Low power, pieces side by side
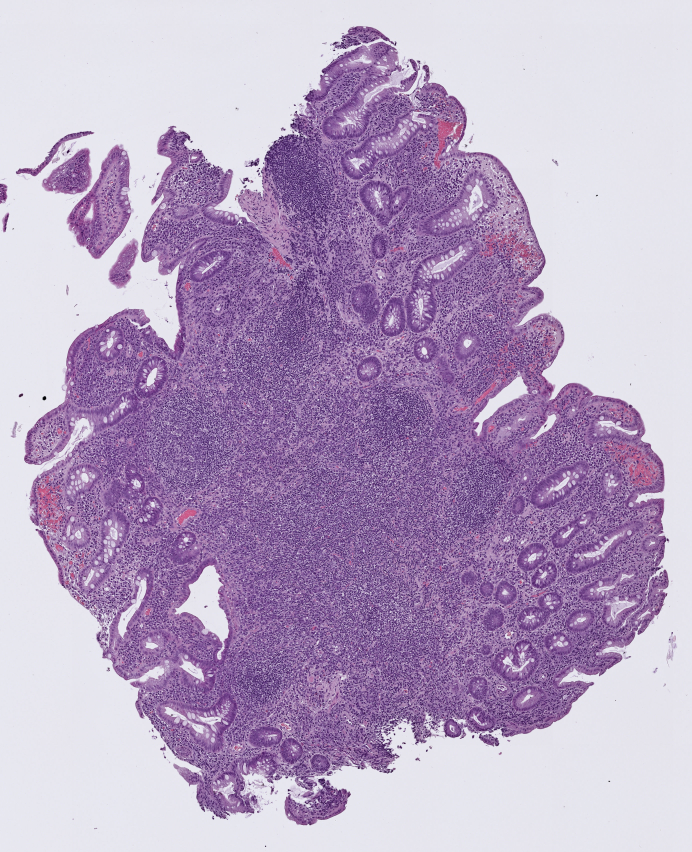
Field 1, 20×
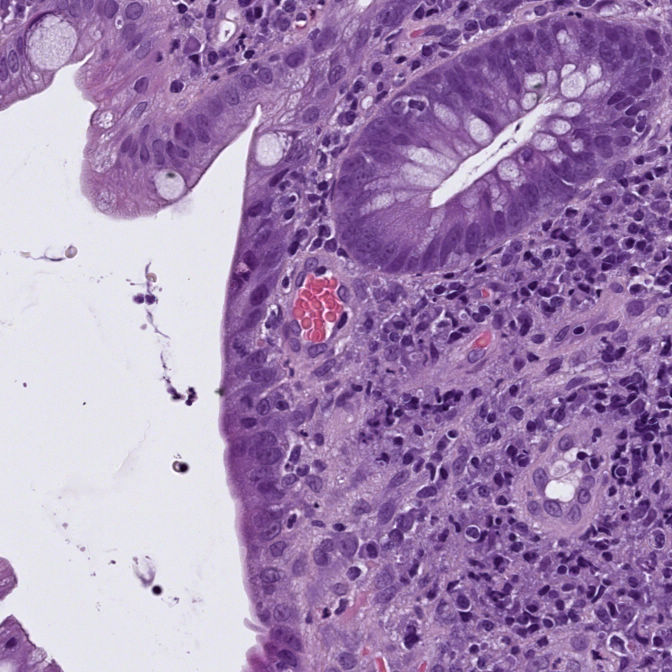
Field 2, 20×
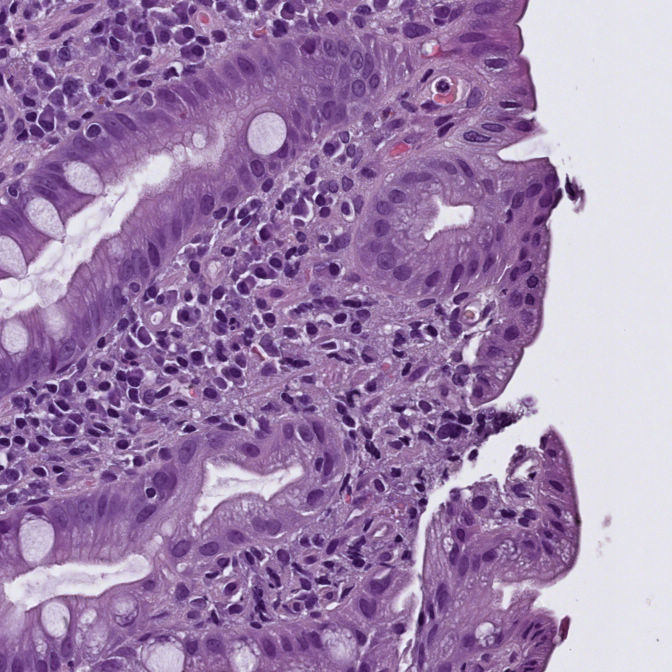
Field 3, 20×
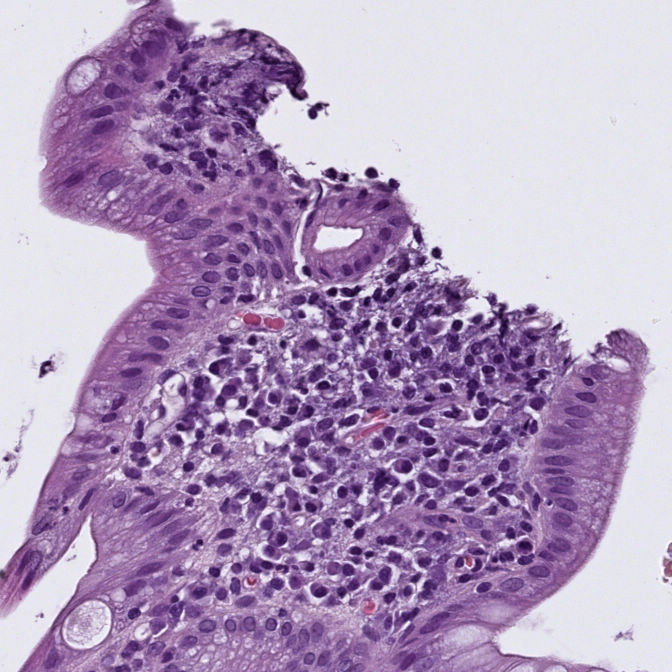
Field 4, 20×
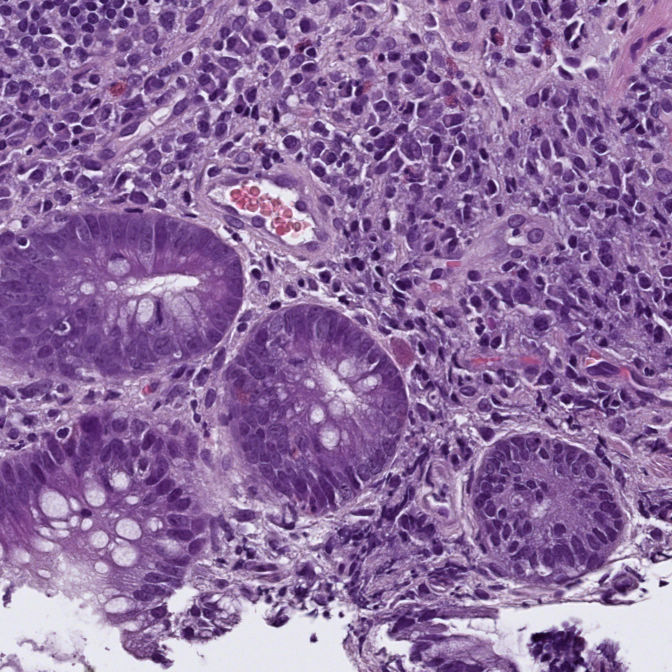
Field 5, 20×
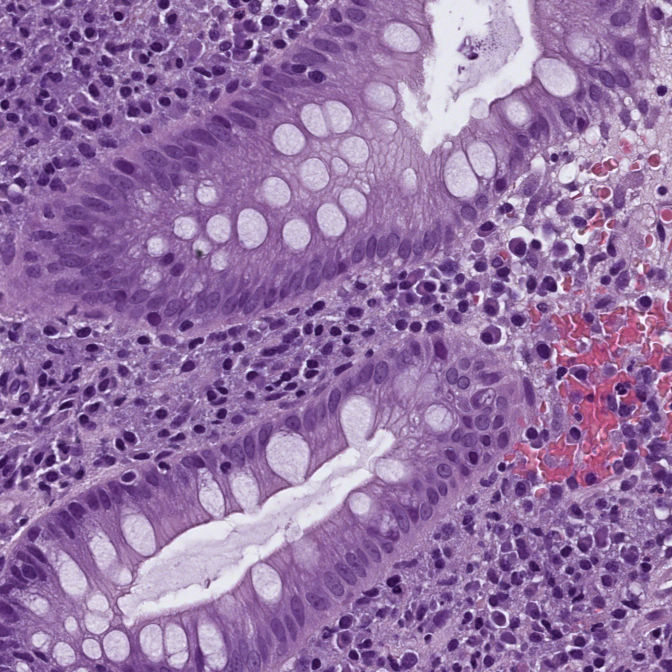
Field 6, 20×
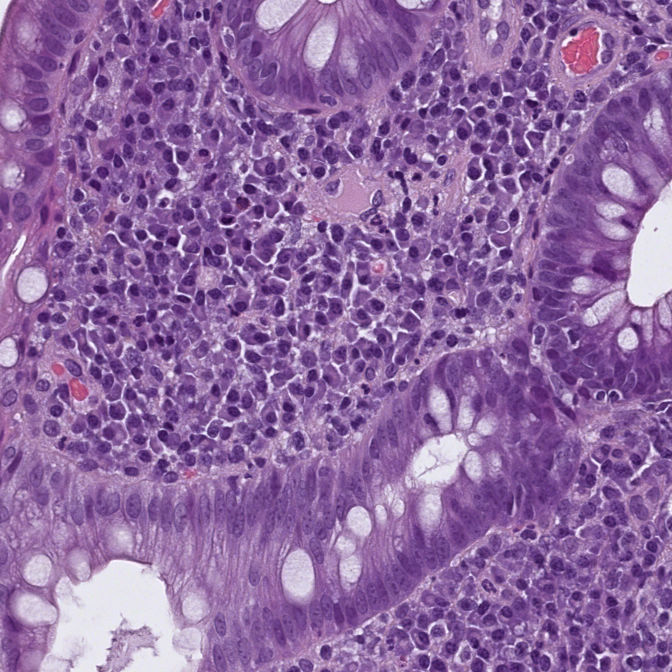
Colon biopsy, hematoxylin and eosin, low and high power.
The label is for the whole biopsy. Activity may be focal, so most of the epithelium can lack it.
Colonic mucosa with active inflammation (intraepithelial neutrophils), in inflammatory bowel disease.